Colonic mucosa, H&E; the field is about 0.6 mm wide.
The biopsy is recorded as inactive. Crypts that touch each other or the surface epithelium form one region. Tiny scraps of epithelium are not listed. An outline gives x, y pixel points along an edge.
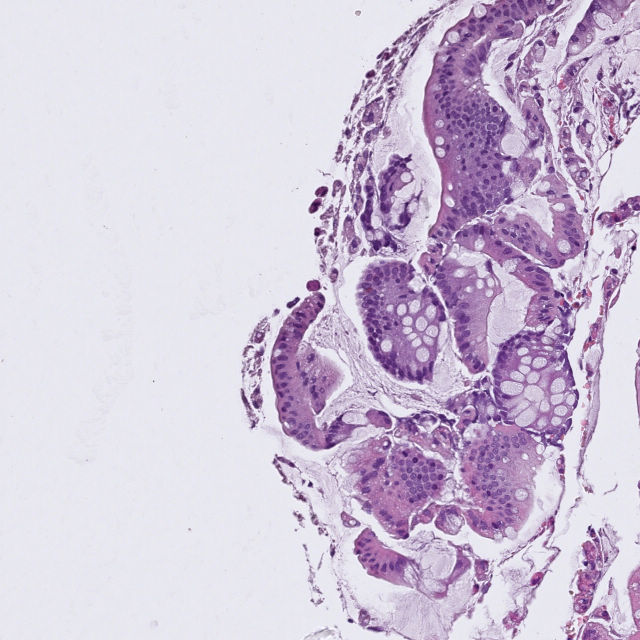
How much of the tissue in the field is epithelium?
About 50%.
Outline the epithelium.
563,0 482,2 446,31 422,104 441,191 417,262 421,271 410,262 374,263 357,287 372,355 397,380 418,384 433,377 449,318 463,364 473,374 489,367 489,315 502,292 496,266 531,293 524,327 499,346 492,376 466,378 470,387 445,403 459,418 455,428 429,434 410,417 394,423 377,409 365,412 363,422 350,410 319,424 338,378 315,352 299,353 326,302 315,289 287,317 271,352 275,406 288,436 316,452 347,442 357,430 383,430 351,448 344,468 363,510 397,540 431,522 453,536 464,525 492,540 518,532 534,505 535,468 573,425 580,394 567,346 582,305 555,288 550,270 582,251 584,219 555,166 536,155 553,143 541,93 533,90 517,104 527,143 513,156 503,149 509,115 483,78 496,43 520,39; excluding 552,218 550,233 546,231 537,220 526,213 518,214 512,219 500,218 492,224 477,224 473,226 466,224 477,217 496,210 503,204 509,203 513,199 514,190 518,185 522,185 527,189 534,187 535,194 547,201
637,0 593,0 584,17 576,26 567,46 571,49 588,48 595,41 597,33 604,30 600,21 601,17 605,17 611,23 615,24
409,155 395,155 378,181 371,173 365,181 366,202 360,221 364,238 375,251 396,251 416,215 412,206 418,203 419,196 413,192 406,198 399,196 415,180
639,195 629,197 625,202 621,201 612,212 603,212 598,215 596,219 600,222 600,225 605,224 609,227 615,222 632,215 635,211 639,210
626,272 623,274 622,278 619,279 617,277 618,270 615,268 612,268 610,270 610,275 607,276 602,284 602,288 603,289 603,297 605,301 605,305 601,307 601,312 600,313 601,314 603,313 606,314 607,313 609,297 612,294 615,288 625,280 627,275
354,542 354,553 367,573 406,587 418,586 424,579 420,563 392,550 372,530 365,529
463,547 456,546 457,548 457,561 453,569 453,571 446,579 443,579 439,581 445,586 445,589 443,591 434,592 434,593 440,598 446,595 446,592 448,589 448,585 454,581 470,566 470,561 467,557 462,553 462,550 464,548
590,524 586,529 586,534 589,538 582,543 582,556 584,558 582,562 586,569 576,572 579,575 577,580 579,592 573,597 573,609 581,614 591,604 597,583 605,573 604,563 608,554 599,535
639,566 631,575 627,585 631,615 635,626 634,632 627,639 639,639